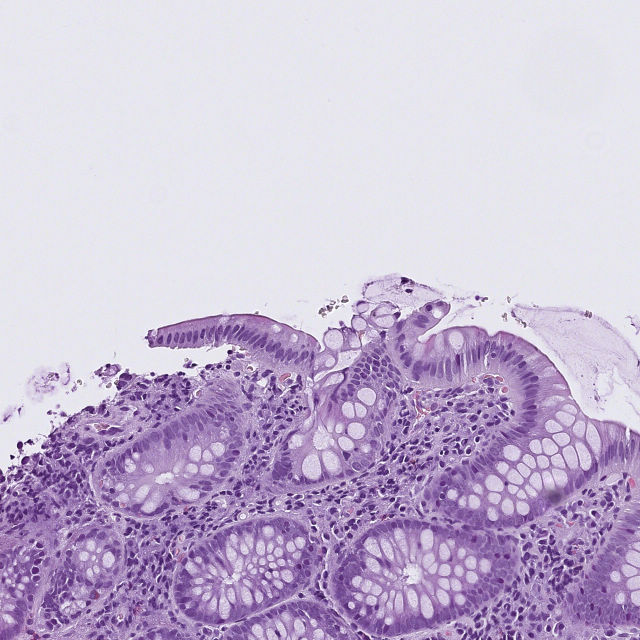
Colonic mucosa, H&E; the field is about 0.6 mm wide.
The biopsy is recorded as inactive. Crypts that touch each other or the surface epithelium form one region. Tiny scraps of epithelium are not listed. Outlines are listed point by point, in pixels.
Epithelium makes up about 55% of the tissue, in 5 regions, 3 cut by the border.
Epithelium:
(236, 384) (221, 380) (188, 412) (113, 453) (94, 476) (103, 501) (126, 514) (153, 518) (200, 504) (236, 469) (245, 443) (245, 407)
(148, 333) (154, 348) (226, 344) (258, 363) (305, 376) (309, 410) (281, 441) (269, 477) (295, 491) (348, 479) (373, 464) (404, 371) (436, 388) (481, 372) (501, 375) (513, 395) (511, 422) (423, 495) (436, 512) (462, 525) (413, 517) (376, 525) (333, 574) (332, 595) (349, 618) (381, 637) (470, 616) (507, 588) (518, 566) (513, 547) (495, 530) (522, 527) (598, 476) (626, 472) (634, 480) (633, 497) (561, 606) (579, 626) (639, 628) (639, 433) (616, 420) (587, 416) (564, 376) (527, 340) (475, 325) (420, 339) (449, 313) (448, 303) (434, 300) (402, 318) (397, 304) (374, 304) (370, 297) (352, 305) (349, 325) (340, 320) (329, 326) (320, 341) (256, 313) (196, 318)
(38, 538) (0, 542) (0, 639) (14, 639) (22, 632) (42, 588) (49, 558)
(113, 533) (91, 527) (65, 546) (42, 602) (42, 616) (51, 627) (80, 618) (121, 578) (125, 555)
(180, 563) (173, 595) (182, 613) (212, 626) (245, 619) (221, 639) (354, 639) (342, 620) (318, 603) (273, 607) (298, 592) (321, 560) (308, 529) (292, 517) (233, 525)